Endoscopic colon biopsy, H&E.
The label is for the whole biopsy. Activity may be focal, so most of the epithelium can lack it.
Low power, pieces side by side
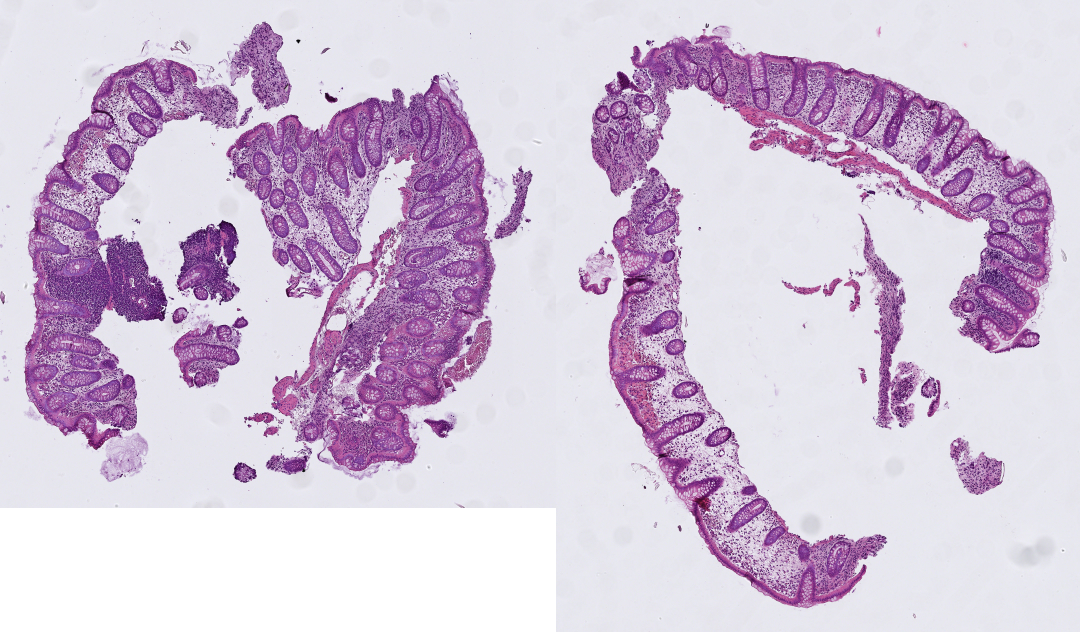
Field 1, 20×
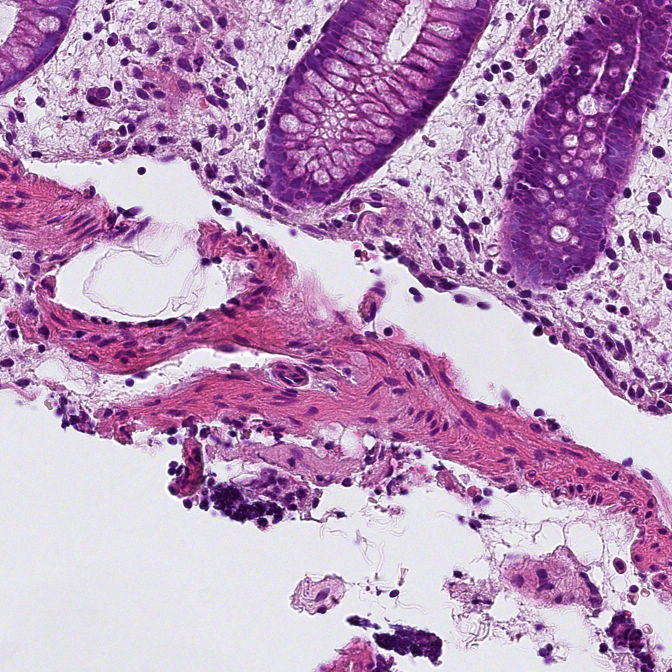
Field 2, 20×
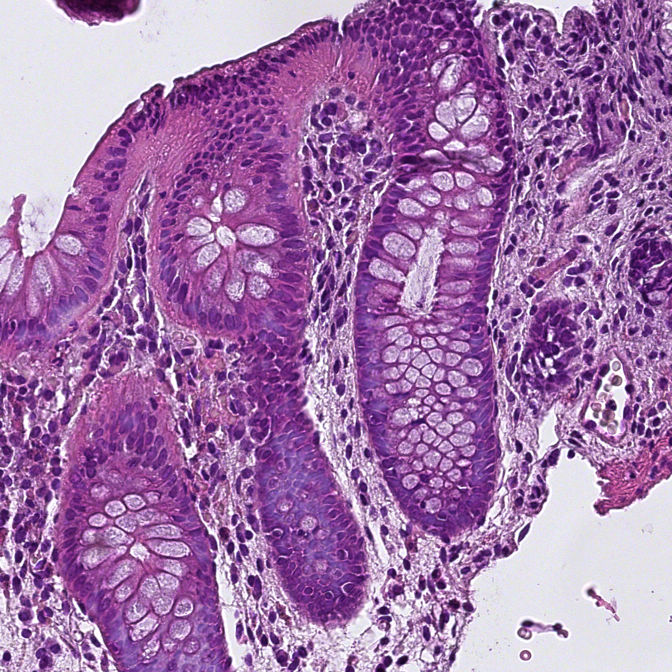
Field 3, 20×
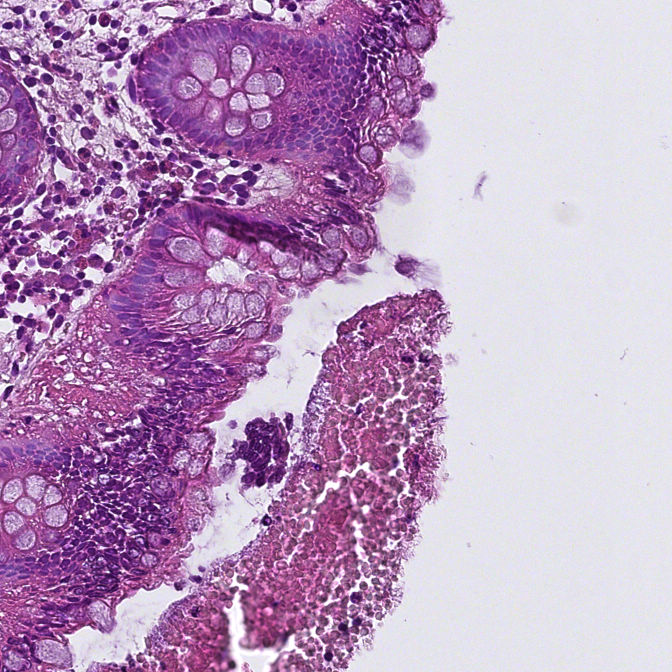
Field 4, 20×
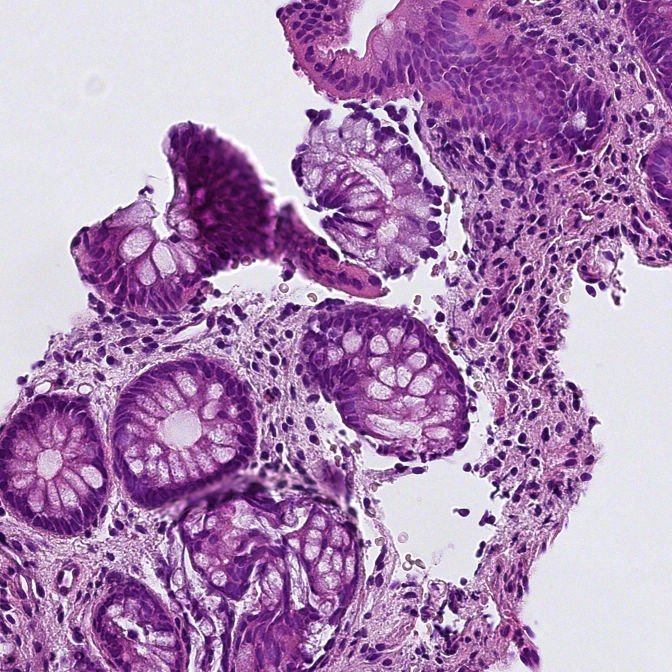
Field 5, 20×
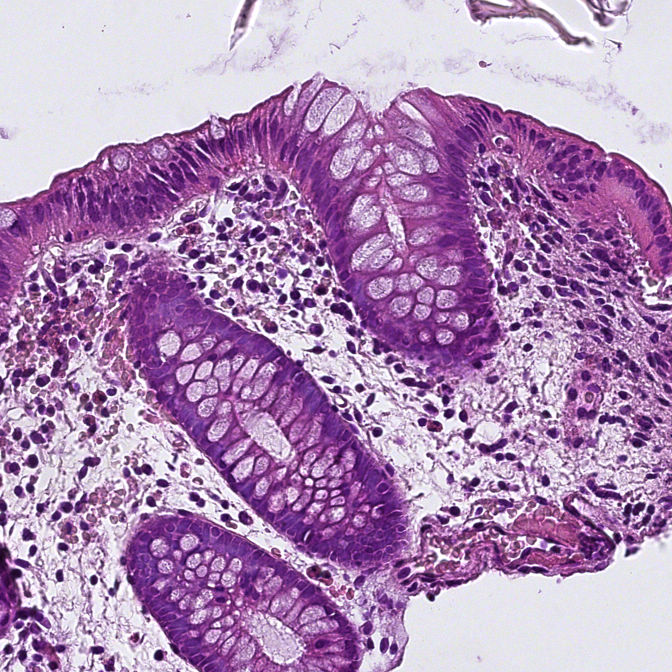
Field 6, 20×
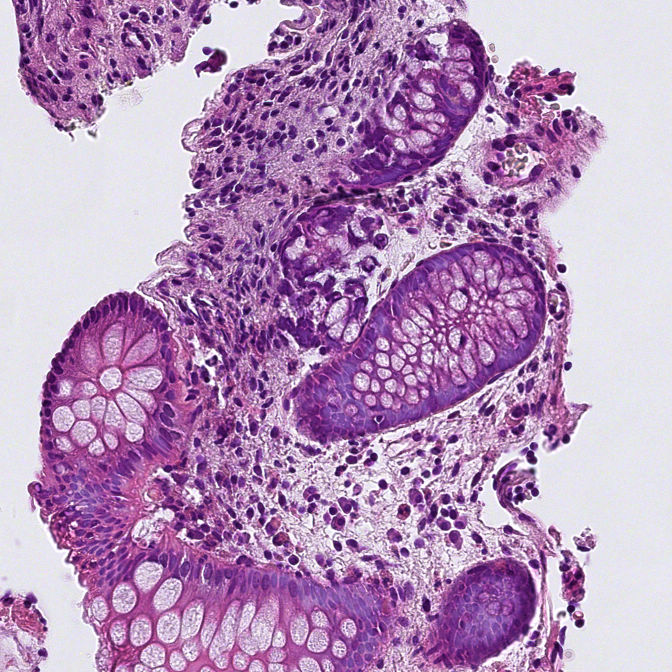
Inactive: the epithelium is free of neutrophils.